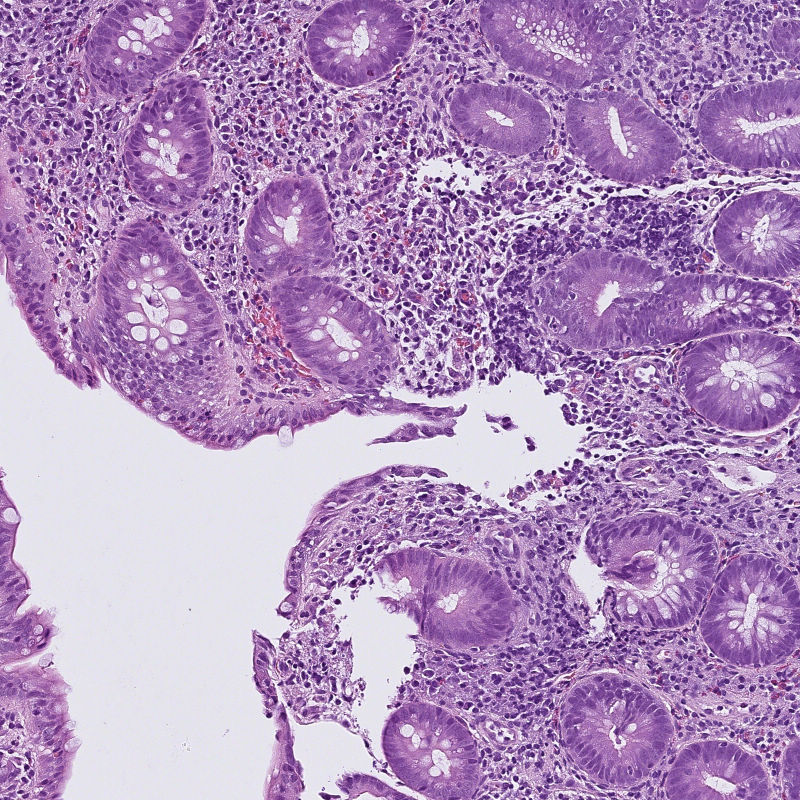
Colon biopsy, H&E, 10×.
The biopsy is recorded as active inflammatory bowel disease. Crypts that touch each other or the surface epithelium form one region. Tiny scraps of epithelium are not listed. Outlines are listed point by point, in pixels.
Epithelium:
(208, 0) (118, 2) (98, 22) (86, 45) (84, 60) (94, 84) (118, 99) (154, 81) (188, 49) (205, 21); excluding (134, 20) (140, 19) (144, 22) (148, 19) (148, 16) (150, 14) (154, 17) (160, 18) (169, 31) (167, 33) (162, 33) (148, 40) (145, 36) (144, 31) (134, 24)
(191, 77) (171, 80) (143, 108) (123, 152) (135, 193) (169, 211) (191, 208) (213, 171) (208, 103)
(392, 1) (347, 0) (328, 8) (308, 32) (307, 54) (315, 72) (353, 88) (394, 68) (411, 48) (415, 31) (410, 17)
(451, 102) (450, 113) (458, 131) (474, 143) (499, 152) (528, 154) (546, 141) (551, 128) (542, 105) (511, 86) (474, 85) (461, 89)
(484, 1) (480, 26) (509, 66) (575, 91) (566, 123) (587, 164) (631, 184) (672, 168) (681, 150) (670, 128) (634, 96) (599, 89) (631, 40) (631, 10) (594, 0); excluding (611, 108) (616, 110) (621, 132) (627, 144) (627, 153) (625, 155) (614, 142) (612, 137) (609, 110)
(654, 0) (655, 4) (659, 8) (673, 12) (685, 18) (689, 16) (696, 16) (701, 14) (705, 10) (709, 0)
(799, 82) (730, 84) (719, 89) (697, 115) (702, 142) (718, 159) (744, 170) (799, 171) (799, 123) (747, 135) (738, 122) (744, 119) (763, 124) (799, 116)
(777, 24) (772, 31) (773, 47) (783, 57) (799, 63) (799, 21)
(0, 163) (0, 268) (31, 333) (69, 380) (95, 386) (104, 377) (119, 379) (156, 421) (216, 450) (283, 429) (295, 433) (342, 410) (358, 414) (384, 404) (383, 390) (398, 365) (384, 320) (349, 291) (307, 275) (328, 266) (335, 245) (324, 196) (310, 178) (270, 182) (254, 204) (244, 241) (253, 268) (273, 283) (271, 307) (290, 347) (352, 399) (268, 406) (231, 420) (219, 415) (215, 403) (227, 379) (219, 309) (153, 219) (138, 217) (122, 230) (99, 274) (94, 307) (72, 327) (67, 343) (59, 335) (48, 264) (11, 205); excluding (328, 321) (334, 319) (350, 335) (350, 337) (353, 340) (358, 341) (360, 345) (352, 350) (338, 345) (327, 330)
(542, 285) (541, 310) (580, 349) (704, 338) (683, 359) (680, 383) (688, 402) (718, 426) (768, 430) (799, 403) (799, 346) (765, 331) (791, 308) (788, 294) (772, 283) (668, 274) (638, 257) (591, 251); excluding (721, 367) (724, 363) (730, 361) (746, 362) (758, 371) (757, 378) (754, 381) (745, 381) (745, 374) (741, 370) (737, 370) (733, 378) (727, 377) (722, 372)
(745, 195) (721, 214) (713, 240) (721, 259) (757, 278) (783, 279) (799, 272) (799, 198) (778, 190)
(0, 466) (0, 702) (17, 704) (27, 718) (39, 767) (40, 799) (59, 799) (77, 749) (64, 682) (53, 673) (25, 665) (46, 648) (53, 632) (38, 610) (18, 612) (30, 595) (30, 582) (13, 557) (20, 515) (4, 487)
(301, 561) (293, 561) (288, 566) (284, 578) (284, 587) (287, 595) (277, 611) (285, 618) (291, 617) (295, 613) (301, 597) (305, 569)
(375, 566) (380, 578) (387, 574) (394, 583) (403, 578) (408, 581) (410, 592) (392, 599) (390, 605) (405, 613) (428, 641) (463, 649) (498, 642) (515, 627) (517, 606) (511, 592) (477, 560) (406, 548) (386, 555)
(587, 531) (585, 551) (612, 582) (604, 601) (617, 620) (655, 630) (681, 627) (712, 589) (701, 634) (717, 655) (764, 667) (798, 645) (799, 587) (776, 562) (742, 555) (717, 578) (711, 533) (664, 513) (599, 521)
(289, 736) (279, 743) (276, 760) (278, 769) (271, 776) (266, 789) (266, 799) (297, 799) (301, 792) (300, 766) (294, 756) (293, 742)
(386, 722) (381, 746) (396, 776) (431, 799) (469, 799) (480, 782) (480, 759) (468, 730) (451, 714) (426, 703) (407, 704)
(592, 675) (568, 697) (565, 745) (592, 779) (610, 787) (633, 785) (664, 754) (674, 731) (661, 700) (634, 681) (612, 673)
(666, 786) (669, 799) (769, 799) (771, 793) (769, 778) (752, 755) (719, 740) (685, 749)
(799, 739) (787, 750) (783, 761) (789, 799) (799, 799)
(338, 783) (338, 788) (346, 795) (345, 799) (355, 799) (364, 793) (369, 793) (377, 798) (415, 799) (391, 787) (375, 776) (364, 773) (347, 775)
Epithelium makes up about 40% of the tissue, in 21 regions, 16 cut by the border.